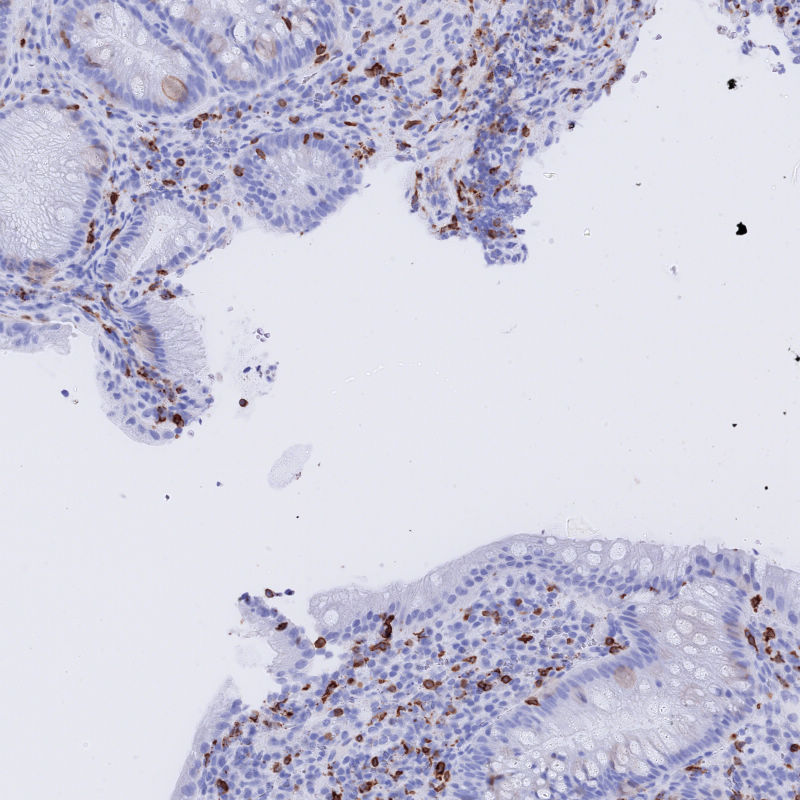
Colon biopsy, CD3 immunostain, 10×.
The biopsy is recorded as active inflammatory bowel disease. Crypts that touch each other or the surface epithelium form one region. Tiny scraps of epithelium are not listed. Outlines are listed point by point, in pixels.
Epithelium:
(34, 94) (0, 111) (0, 272) (46, 279) (88, 243) (113, 157) (79, 105)
(15, 0) (0, 0) (0, 90) (9, 69) (9, 41) (14, 27)
(55, 36) (84, 82) (161, 117) (206, 99) (203, 62) (246, 94) (319, 60) (343, 22) (335, 0) (71, 0)
(143, 192) (131, 202) (124, 230) (94, 273) (98, 290) (133, 325) (154, 379) (178, 399) (209, 407) (214, 397) (198, 377) (206, 354) (196, 320) (157, 298) (155, 282) (208, 244) (210, 221) (200, 205) (176, 190); excluding (171, 217) (176, 222) (171, 228) (168, 228) (167, 225) (165, 224) (162, 226) (161, 229) (162, 230) (165, 228) (166, 231) (160, 247) (158, 249) (154, 249) (150, 253) (149, 257) (133, 273) (132, 268) (140, 257) (153, 232) (156, 223) (156, 218) (160, 215)
(267, 134) (241, 154) (232, 182) (244, 209) (269, 230) (309, 233) (359, 191) (363, 174) (339, 143) (316, 131)
(0, 315) (0, 349) (33, 353) (43, 350) (46, 344) (55, 346) (67, 342) (69, 332) (61, 324) (33, 324)
(799, 572) (768, 561) (759, 569) (760, 554) (543, 530) (478, 546) (407, 583) (314, 595) (317, 645) (258, 595) (243, 593) (237, 606) (249, 635) (276, 652) (266, 671) (287, 700) (312, 685) (320, 646) (415, 631) (507, 571) (538, 570) (603, 606) (623, 645) (490, 725) (461, 758) (449, 799) (613, 799) (722, 746) (755, 713) (766, 689) (749, 652) (750, 598) (759, 595) (799, 633)
(232, 679) (226, 681) (225, 687) (214, 697) (199, 723) (191, 750) (169, 799) (197, 798) (206, 770) (215, 762) (215, 753) (221, 737) (243, 706) (242, 699) (230, 697) (227, 693) (233, 686)
(725, 799) (708, 768) (693, 771) (682, 790) (666, 799)
Epithelium makes up about 45% of the tissue, in 9 regions, 7 cut by the border.